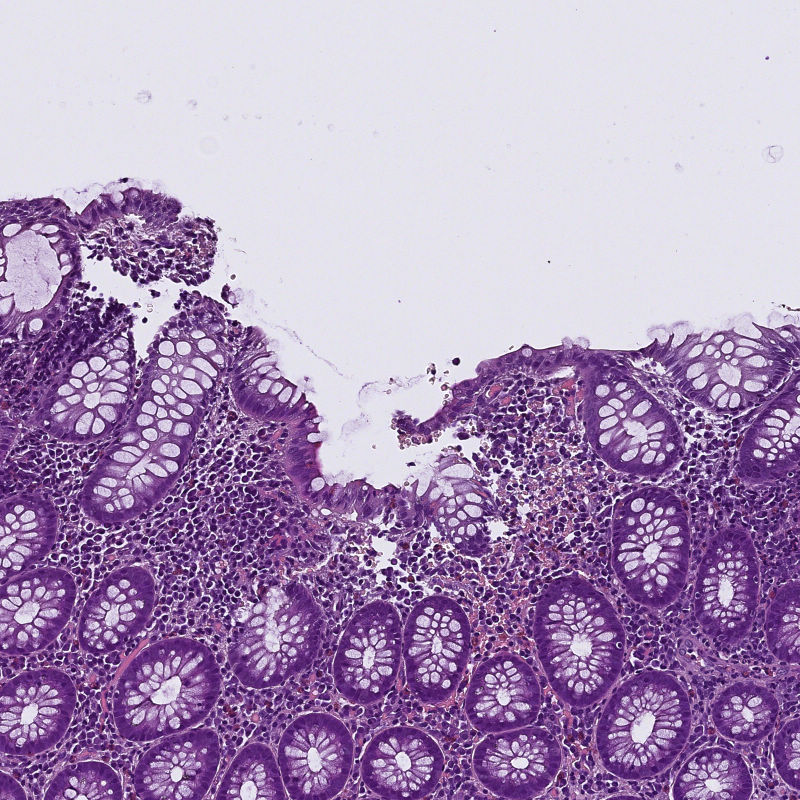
Colonic mucosa, H&E; the field is about 0.7 mm wide.
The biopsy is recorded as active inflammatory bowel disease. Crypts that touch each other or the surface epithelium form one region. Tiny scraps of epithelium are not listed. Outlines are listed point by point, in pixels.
Epithelium:
179,202 137,186 101,194 80,212 50,197 0,202 0,336 34,341 67,311 83,273 80,235 126,216 167,230; excluding 44,237 61,272 55,293 41,308 23,311 12,304 2,311 0,303 5,296 0,286 7,281 9,244 25,233
36,414 37,424 50,435 78,444 107,438 127,421 80,496 86,514 104,525 149,510 182,474 211,397 227,376 245,413 264,422 289,424 285,466 301,497 313,507 366,520 391,503 402,529 432,526 468,557 483,555 491,541 492,496 475,479 445,475 451,494 436,481 422,492 417,481 408,488 379,489 363,480 330,483 320,462 323,442 315,406 280,374 259,329 246,328 231,352 221,314 224,306 196,290 179,293 173,304 178,313 159,326 139,379 132,336 112,332 70,356
799,326 765,328 758,337 733,330 714,331 706,339 694,333 678,344 671,335 620,353 577,344 526,344 482,362 474,377 453,388 432,418 420,422 404,416 396,426 406,434 426,436 452,425 470,410 477,394 502,375 544,377 572,369 579,378 580,407 595,450 616,470 658,476 680,460 683,435 672,415 636,380 635,365 645,360 661,364 683,395 718,416 733,416 762,403 799,362
799,371 745,434 737,473 748,483 776,479 799,461
38,494 21,494 0,504 0,652 10,656 37,652 52,642 70,618 77,594 66,572 34,568 50,552 58,528 53,505
0,408 0,465 10,450 18,433 15,420 9,417
646,487 628,496 615,513 612,564 630,596 660,608 684,587 691,531 680,500 663,488
146,570 140,567 118,570 87,601 78,627 78,640 88,653 107,654 143,629 156,600 154,581
193,639 155,644 118,679 113,713 120,733 136,742 165,738 136,768 134,785 142,799 202,799 218,767 217,735 193,727 212,710 222,679 212,652; excluding 177,677 180,681 180,688 176,698 168,703 160,704 154,702 153,697 156,695 163,684 167,681
294,582 263,580 250,598 247,618 233,629 229,661 250,687 283,683 317,656 325,622 307,590
461,607 448,597 433,595 413,610 403,630 393,606 382,601 366,606 349,623 333,667 336,686 353,702 378,701 396,682 405,661 407,682 421,701 447,700 456,690 472,650 471,627
565,576 539,600 534,639 555,693 581,708 599,701 617,680 626,637 608,600 586,580
738,528 721,530 709,541 693,598 695,616 706,632 729,645 747,634 760,595 757,555 748,535
793,582 773,597 764,631 769,648 778,658 799,664 799,582
64,673 43,668 24,673 3,686 0,691 2,751 30,756 54,746 64,736 77,702 76,689
45,799 123,799 119,777 110,767 100,762 81,762 58,774
353,740 332,716 304,715 283,735 277,756 261,744 247,746 227,771 215,799 243,799 246,782 255,788 252,799 286,799 287,790 295,799 330,799 349,777
436,743 414,727 393,727 380,733 362,760 362,778 377,794 365,799 424,798 436,787 444,767
504,652 476,670 466,693 468,717 490,734 478,746 473,766 498,795 529,799 555,777 562,755 558,742 533,724 542,699 535,674 524,660
664,672 634,676 613,695 601,715 596,747 605,767 623,779 640,780 664,770 690,733 690,700 682,686; excluding 651,714 654,717 654,722 650,734 644,742 635,741 633,739 633,727 641,722 643,716 646,714
752,778 741,755 722,747 708,748 691,757 674,781 673,797 749,799
737,682 724,690 712,707 715,725 723,735 737,742 762,740 777,722 779,705 763,686
799,719 789,722 781,730 774,747 774,762 780,775 799,790
0,772 0,799 27,799 25,792 13,778
Epithelium makes up about 50% of the tissue, in 24 regions, 15 cut by the border.